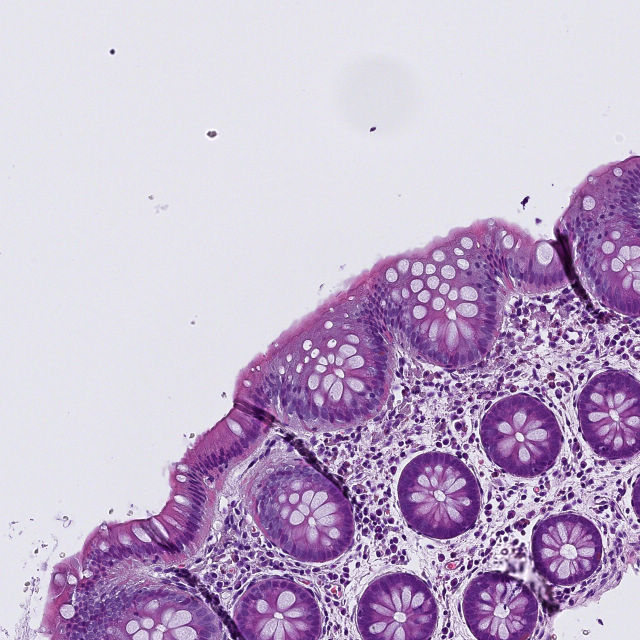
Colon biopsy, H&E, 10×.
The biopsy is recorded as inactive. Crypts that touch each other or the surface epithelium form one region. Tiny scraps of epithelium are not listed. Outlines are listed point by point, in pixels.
Epithelium:
639,156 590,173 552,239 499,219 459,227 380,262 241,373 228,414 176,464 163,509 105,524 55,567 42,617 48,639 218,639 201,601 139,569 197,553 232,472 275,425 332,431 378,413 396,345 444,368 470,365 492,346 511,293 580,277 606,305 639,317
609,370 597,375 583,389 578,419 584,438 595,453 618,461 639,453 639,381 625,372
257,472 245,493 246,508 279,548 300,561 323,563 351,546 355,524 350,503 325,472 289,461
431,451 415,458 403,470 398,501 414,530 429,538 448,540 470,529 478,518 482,503 480,490 464,463 448,453
515,395 498,402 485,415 480,435 493,462 512,475 529,479 553,466 562,448 562,433 544,405 528,395
235,609 236,629 241,639 318,639 322,630 322,616 314,597 290,580 262,581 241,598
369,586 361,598 357,626 363,639 431,638 440,611 423,580 410,573 395,572
474,579 463,597 464,618 477,639 527,639 539,613 536,598 527,585 505,571 489,571
579,514 553,515 543,520 532,536 535,568 556,586 565,587 590,578 602,561 601,534
Epithelium makes up about 60% of the tissue, in 9 regions, 5 cut by the border.